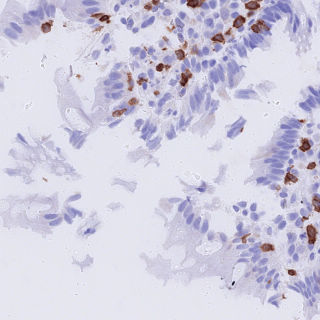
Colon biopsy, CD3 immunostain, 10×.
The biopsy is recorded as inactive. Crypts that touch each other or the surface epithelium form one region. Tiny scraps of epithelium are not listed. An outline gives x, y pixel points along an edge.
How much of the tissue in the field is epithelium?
About 60%.
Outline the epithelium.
(0, 35) (15, 45) (15, 41) (25, 42) (47, 34) (54, 27) (59, 10) (70, 24) (78, 22) (77, 28) (90, 28) (87, 36) (92, 45) (87, 54) (82, 49) (80, 57) (84, 62) (95, 62) (102, 51) (107, 54) (116, 50) (113, 18) (123, 7) (128, 11) (138, 7) (141, 0) (31, 0) (27, 9) (15, 0) (8, 0) (0, 15)
(141, 102) (135, 94) (134, 81) (128, 66) (121, 60) (114, 59) (110, 71) (105, 76) (98, 78) (89, 113) (85, 111) (81, 99) (70, 83) (70, 79) (74, 75) (73, 71) (69, 70) (62, 80) (58, 79) (61, 68) (57, 68) (55, 71) (54, 82) (57, 86) (60, 110) (65, 112) (70, 108) (75, 109) (79, 117) (92, 129) (102, 125) (110, 129) (114, 128) (125, 117) (133, 115) (141, 107)
(319, 1) (315, 4) (316, 16) (313, 17) (306, 12) (300, 0) (272, 0) (262, 9) (246, 32) (228, 45) (219, 61) (208, 72) (204, 81) (193, 87) (181, 102) (180, 108) (169, 120) (163, 121) (153, 115) (149, 115) (145, 119) (141, 117) (134, 119) (132, 132) (140, 133) (139, 138) (145, 142) (145, 147) (139, 146) (128, 153) (129, 158) (133, 162) (145, 158) (146, 165) (151, 162) (156, 164) (158, 161) (153, 153) (161, 146) (164, 137) (167, 140) (172, 140) (177, 137) (178, 132) (184, 132) (187, 129) (193, 133) (198, 131) (201, 136) (204, 135) (215, 122) (215, 112) (219, 107) (219, 99) (230, 100) (228, 89) (235, 90) (233, 94) (235, 98) (245, 100) (259, 99) (259, 91) (264, 94) (269, 92) (272, 84) (266, 80) (256, 85) (251, 84) (246, 88) (237, 87) (245, 76) (244, 69) (246, 66) (238, 62) (236, 58) (247, 59) (248, 53) (256, 48) (268, 49) (272, 43) (272, 30) (275, 28) (275, 24) (284, 18) (286, 21) (282, 31) (288, 33) (290, 41) (295, 44) (298, 51) (306, 50) (310, 46) (310, 38) (315, 31) (315, 24) (319, 21)
(130, 51) (133, 56) (145, 63) (178, 63) (183, 59) (174, 51) (163, 48) (156, 49) (151, 46) (132, 48)
(319, 83) (309, 84) (300, 92) (301, 98) (296, 103) (305, 116) (298, 117) (291, 112) (284, 115) (268, 143) (252, 160) (250, 181) (255, 185) (266, 186) (276, 194) (281, 191) (303, 131) (319, 109)
(79, 191) (75, 191) (73, 194) (66, 198) (60, 210) (58, 198) (56, 197) (52, 203) (51, 210) (42, 215) (43, 220) (47, 222) (51, 227) (56, 227) (63, 222) (67, 224) (72, 224) (73, 220) (76, 217) (82, 218) (83, 212) (69, 204) (70, 202) (77, 200) (81, 197) (81, 193)
(159, 201) (156, 213) (164, 219) (168, 231) (163, 247) (167, 250) (176, 245) (185, 249) (179, 269) (171, 269) (170, 260) (159, 254) (146, 260) (165, 281) (177, 273) (186, 277) (186, 283) (196, 277) (218, 276) (229, 291) (252, 294) (276, 308) (289, 289) (303, 298) (306, 319) (319, 314) (319, 255) (303, 271) (285, 268) (276, 247) (258, 224) (264, 213) (254, 205) (239, 202) (233, 207) (235, 231) (229, 237) (223, 231) (209, 228) (210, 215) (201, 210) (214, 210) (212, 203) (198, 206) (197, 198) (190, 195)